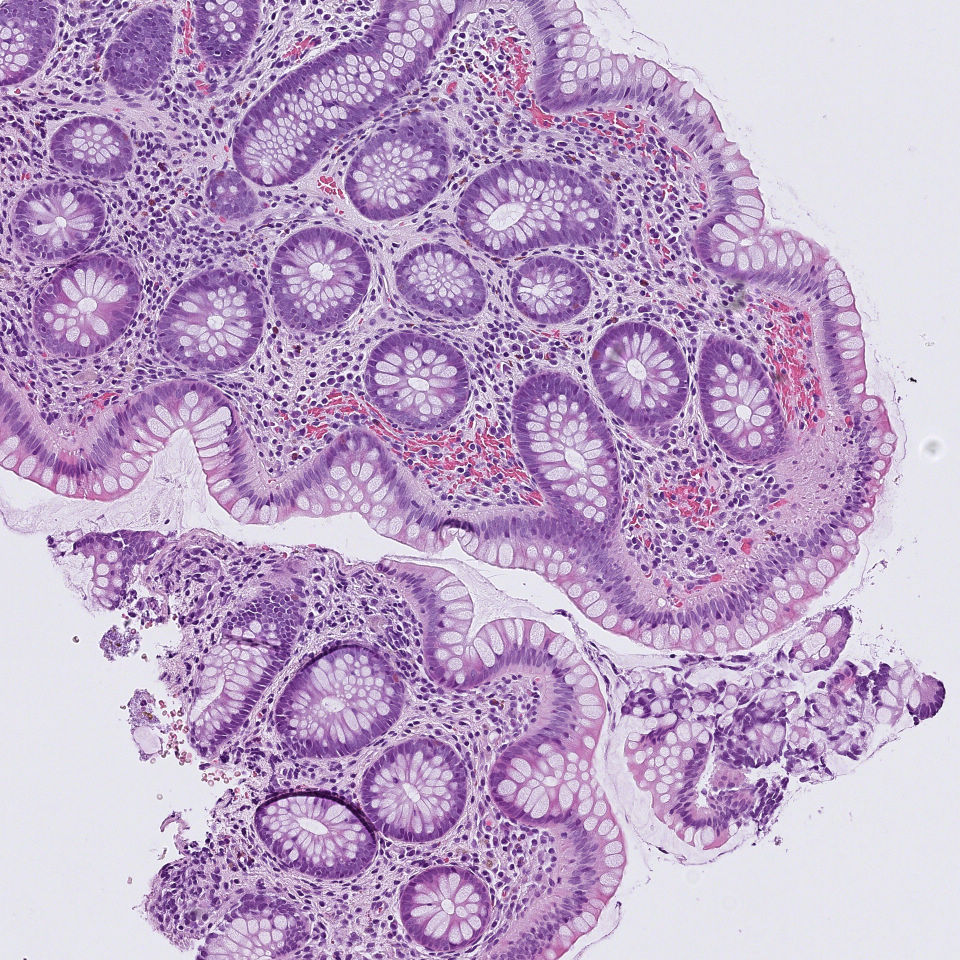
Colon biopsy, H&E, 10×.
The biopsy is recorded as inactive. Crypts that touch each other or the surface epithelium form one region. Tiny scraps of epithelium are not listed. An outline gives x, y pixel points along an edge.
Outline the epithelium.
0,372 0,466 18,474 32,461 26,478 57,495 109,502 130,493 149,471 157,444 179,429 198,440 200,426 226,410 218,439 197,449 209,495 238,522 266,525 357,512 381,534 421,552 442,550 456,539 480,562 537,573 616,635 699,656 746,650 803,617 807,604 855,558 853,548 872,523 898,439 883,400 866,392 862,327 842,320 859,312 854,302 842,305 832,298 827,251 790,230 765,231 762,215 746,224 740,198 761,201 757,188 736,186 754,173 742,154 728,153 733,143 709,100 696,90 684,95 686,83 658,64 646,75 648,62 613,55 609,69 592,74 590,63 575,55 586,24 571,19 576,6 561,13 559,0 381,0 364,35 293,71 248,112 232,143 235,168 207,184 208,207 227,222 251,217 258,201 248,180 263,188 298,181 338,139 402,98 459,20 486,7 517,8 538,48 534,89 540,104 556,113 608,105 645,108 701,160 712,186 714,211 694,240 703,264 732,281 783,293 817,317 830,400 855,449 851,486 812,522 753,552 731,580 669,605 642,593 619,534 623,493 612,434 588,393 557,371 531,377 512,406 519,454 544,504 535,511 522,507 467,516 423,503 386,447 366,430 344,433 281,482 260,482 234,406 200,381 164,383 116,405 71,450 43,430
53,0 11,0 0,10 0,88 18,85 43,67 56,39 58,18
54,135 52,157 73,173 111,180 130,168 132,144 124,129 104,116 73,119
167,8 155,6 136,14 109,47 104,78 116,91 141,93 152,87 168,67 176,29
195,0 195,38 203,58 217,69 236,65 251,48 261,19 262,0
436,118 406,120 370,138 357,153 344,188 363,216 376,222 398,220 439,194 450,171 448,131
71,183 35,186 18,200 12,213 15,245 27,257 43,263 86,251 97,239 104,208 92,194
130,263 106,253 78,257 46,284 34,302 33,325 50,352 88,357 124,333 142,296
327,226 291,236 270,270 278,314 291,328 311,335 347,320 363,302 373,274 362,246
402,258 394,283 409,304 454,320 472,318 483,310 486,286 465,254 446,244 424,243
456,208 457,223 468,241 502,259 546,247 588,247 609,239 618,222 612,205 590,180 541,160 511,160 491,168 469,186; excluding 525,205 523,215 513,225 506,229 496,230 489,225 488,219 499,207 511,204
530,258 511,280 511,297 520,314 545,326 566,323 579,315 592,294 588,276 564,258
216,269 190,279 173,295 157,334 171,359 196,371 226,374 255,353 265,311 252,278
390,335 368,358 364,382 372,401 409,430 445,428 462,413 471,393 464,358 438,338 411,331
624,322 596,343 589,361 593,381 606,406 627,424 644,431 661,428 688,397 684,355 662,329
712,336 698,368 699,405 709,433 740,461 783,459 794,440 763,366 745,345
164,534 154,530 91,532 74,542 72,553 92,561 91,594 102,608 114,610 120,606 135,567 167,546
294,565 281,566 236,607 198,669 188,739 208,761 246,724 292,656 307,609
383,558 377,571 404,593 423,621 424,657 435,682 461,692 503,674 530,674 544,684 538,721 494,764 488,781 494,801 510,818 556,832 564,880 555,896 526,916 490,959 559,959 595,927 628,862 622,828 607,798 598,796 593,785 595,752 609,710 599,679 585,660 572,661 577,649 560,656 569,641 549,627 535,643 532,619 490,621 470,640 473,620 458,616 443,597 451,572
943,682 923,675 905,694 908,670 882,664 862,676 847,660 794,713 800,701 791,685 803,673 831,668 851,636 851,614 831,609 742,685 720,679 700,689 675,677 667,683 655,673 620,710 625,718 656,722 636,740 627,739 624,754 660,821 681,839 691,831 703,847 721,847 753,808 745,771 775,763 801,783 831,781 837,775 828,755 858,761 881,711 890,713 892,727 904,713 920,720 934,716 943,706
464,762 444,742 413,737 366,771 363,810 326,790 279,789 258,807 254,825 286,868 322,881 350,878 371,864 378,833 423,844 458,823 469,793
377,647 338,641 298,670 274,710 285,747 302,758 340,759 370,746 400,719 407,692
310,926 299,909 277,895 248,894 207,936 198,959 285,959 303,945
438,866 414,877 402,890 400,917 417,943 452,953 482,937 493,904 486,886 470,871
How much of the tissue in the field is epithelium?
About 50%.